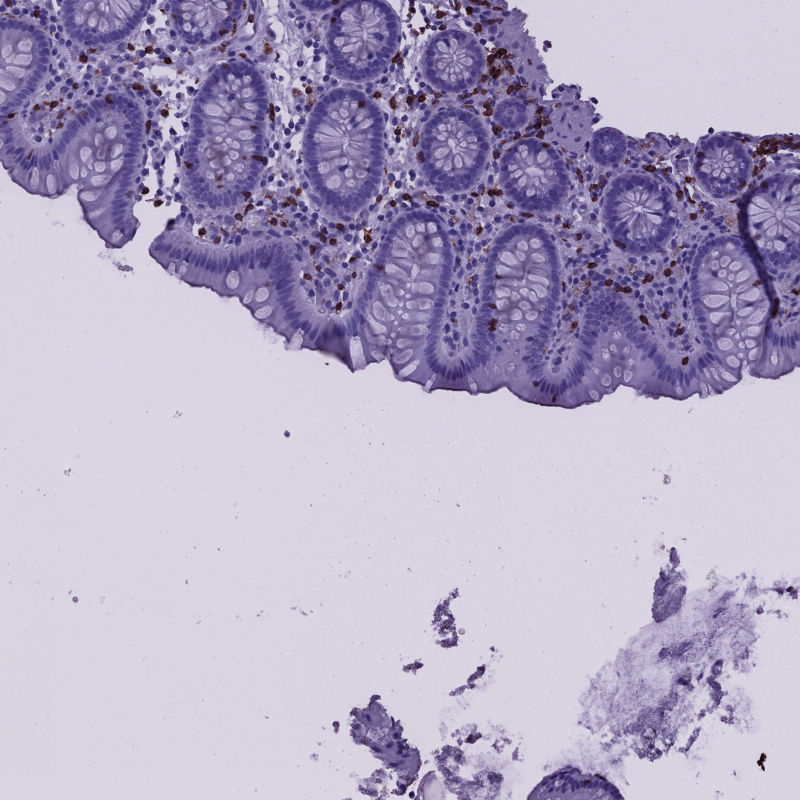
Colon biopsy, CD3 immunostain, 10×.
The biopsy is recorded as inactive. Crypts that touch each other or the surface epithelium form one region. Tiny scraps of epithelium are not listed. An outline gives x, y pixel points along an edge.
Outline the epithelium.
0,21 0,166 32,195 55,199 74,189 85,222 107,246 122,248 139,226 141,108 126,95 108,94 79,110 52,140 35,144 20,114 48,73 50,44 28,21
62,20 69,35 79,43 109,45 128,37 139,26 149,0 62,0
170,17 186,42 209,45 233,29 242,14 244,0 170,0
244,61 215,69 191,107 182,187 200,209 239,208 266,164 269,90 259,71
294,0 311,11 333,10 326,33 328,56 344,79 364,82 376,77 398,47 400,22 385,0
339,88 315,106 303,136 302,155 319,209 328,216 346,218 365,207 378,188 384,167 385,122 379,107 364,94
456,108 441,111 428,121 422,130 417,153 425,177 446,192 463,191 472,186 482,173 489,152 488,134 481,121
450,29 435,35 427,42 421,65 424,75 434,86 444,91 458,92 471,87 480,77 484,66 484,53 470,34 460,29
509,98 502,101 498,105 495,113 495,118 500,126 503,128 516,129 523,126 527,122 529,117 529,107 524,100
605,127 598,130 593,135 589,146 589,153 592,159 598,164 609,166 623,159 629,141 628,138 617,129
799,368 799,320 776,325 770,266 799,260 799,175 776,174 745,190 751,157 729,134 703,141 693,163 712,196 738,196 738,233 707,241 693,259 689,293 699,348 692,355 669,352 628,300 605,290 586,305 566,363 552,368 547,353 561,296 560,259 548,233 534,224 513,226 494,241 472,329 458,354 442,343 454,255 447,230 431,213 407,213 389,227 352,308 339,317 321,315 303,301 299,262 288,241 211,247 171,225 149,248 165,271 236,299 290,347 353,371 385,362 398,380 428,390 478,395 505,389 531,404 575,409 619,387 682,401 722,394 746,372 775,380
515,143 500,164 504,194 527,211 548,213 558,209 569,194 570,179 564,161 544,142 524,139
626,174 615,180 605,194 602,218 613,242 625,253 651,254 669,239 677,218 677,206 670,193 655,180 641,174
527,798 625,799 617,787 606,779 587,775 575,769 561,769 546,776
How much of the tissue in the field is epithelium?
About 50%.